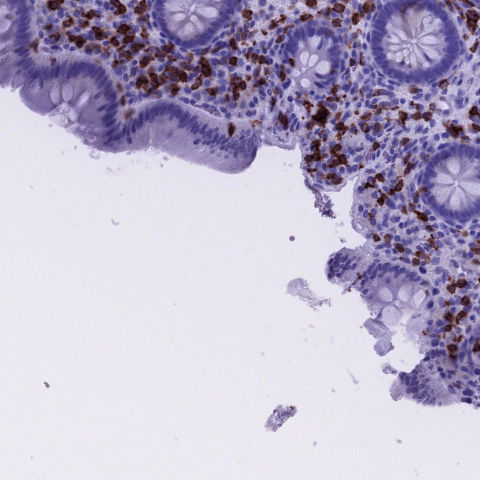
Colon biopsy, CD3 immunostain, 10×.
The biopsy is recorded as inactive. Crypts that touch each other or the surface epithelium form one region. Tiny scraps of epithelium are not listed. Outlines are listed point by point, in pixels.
Epithelium:
0,0 0,86 16,90 37,113 58,117 87,145 107,152 154,149 225,173 240,172 257,157 261,135 243,123 167,101 124,109 103,66 44,55 27,0
153,20 180,48 196,48 231,25 244,0 153,0
319,21 298,27 289,36 280,53 280,64 287,83 299,93 310,97 319,95 333,85 343,64 340,37
383,5 372,21 371,51 383,73 402,84 426,84 444,76 460,54 460,35 443,5 436,0 392,0
330,258 327,277 355,289 369,308 372,317 366,326 375,339 373,349 378,356 383,357 394,350 392,338 395,328 404,319 407,320 405,330 411,342 442,341 439,299 431,293 428,282 415,271 400,264 371,258 359,249 344,248
461,141 427,162 419,186 423,200 437,215 466,223 479,217 479,147
389,387 389,396 395,402 405,399 425,407 444,407 452,399 437,378 424,366 403,371
Epithelium makes up about 40% of the tissue, in 7 regions, 4 cut by the border.